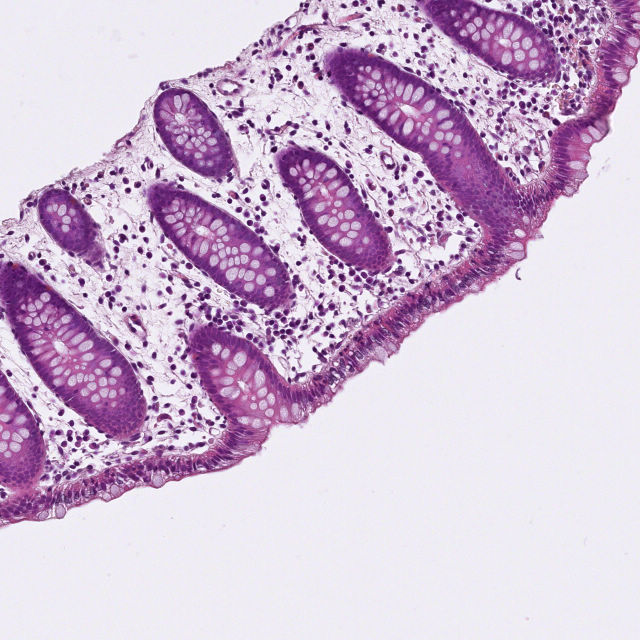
Colonic mucosa, H&E; the field is about 0.6 mm wide.
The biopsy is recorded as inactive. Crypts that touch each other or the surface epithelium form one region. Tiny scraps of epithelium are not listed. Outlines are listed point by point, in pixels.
Epithelium makes up about 45% of the tissue, in 7 regions, 3 cut by the border.
Epithelium:
639,0 605,0 614,20 597,52 596,85 584,112 554,135 544,174 526,184 506,174 464,114 429,83 362,49 340,49 330,55 326,67 332,82 361,114 421,157 440,185 481,226 478,246 450,273 404,295 303,383 285,379 266,355 244,339 212,325 199,328 190,340 192,362 226,421 221,437 201,454 158,454 44,492 36,490 47,454 43,436 0,365 0,480 13,492 0,500 0,528 22,521 62,519 72,508 94,500 108,502 135,488 157,489 168,482 240,464 261,449 274,427 306,421 371,362 383,364 431,315 480,293 521,262 555,201 573,196 587,178 592,145 610,132 610,115 638,63
162,93 154,104 153,118 169,152 201,176 211,179 224,176 232,168 235,155 214,113 190,90 172,88
414,0 445,35 499,72 543,82 559,70 552,42 517,14 472,0
47,190 38,202 38,218 46,232 59,246 100,268 105,251 94,220 66,189
152,188 148,194 152,215 165,235 196,267 232,294 261,308 273,310 287,302 290,295 287,270 254,232 190,191 164,184
284,150 276,159 278,172 311,233 357,267 385,267 392,258 390,241 338,163 312,148
4,264 0,300 14,337 45,385 106,434 124,439 138,431 147,403 124,355 26,267